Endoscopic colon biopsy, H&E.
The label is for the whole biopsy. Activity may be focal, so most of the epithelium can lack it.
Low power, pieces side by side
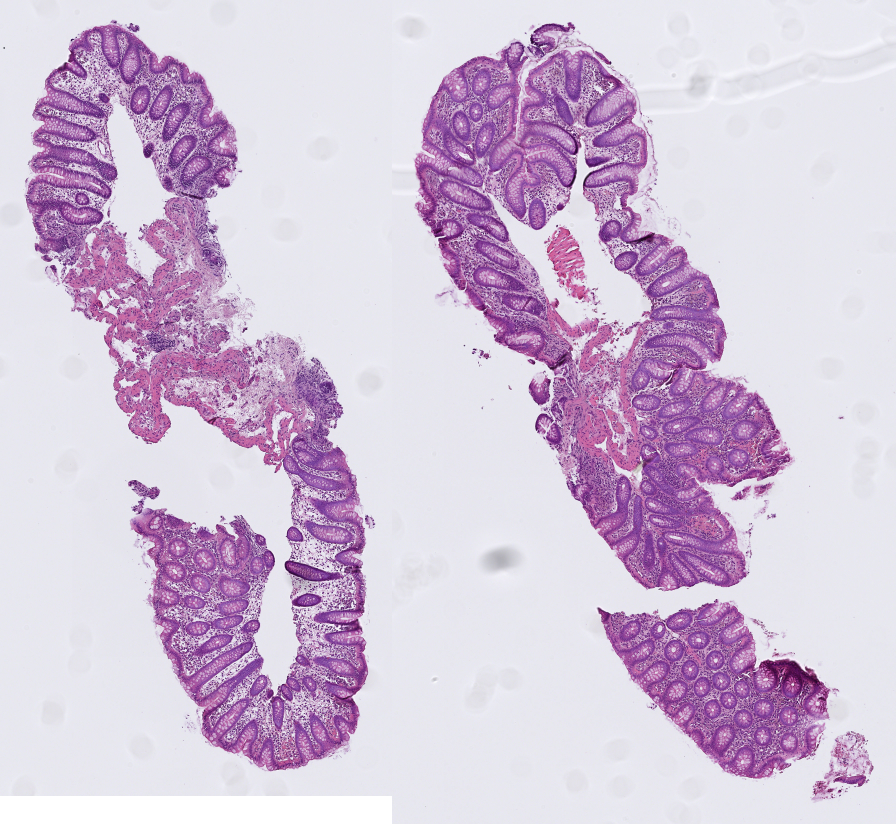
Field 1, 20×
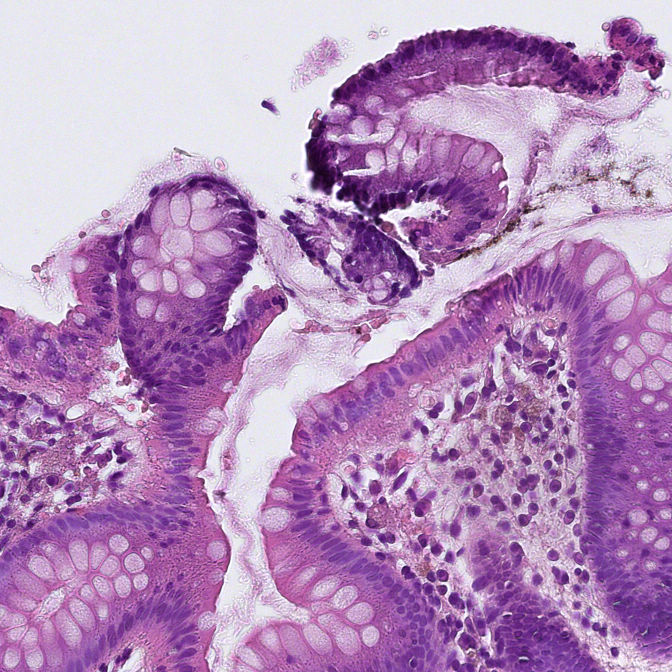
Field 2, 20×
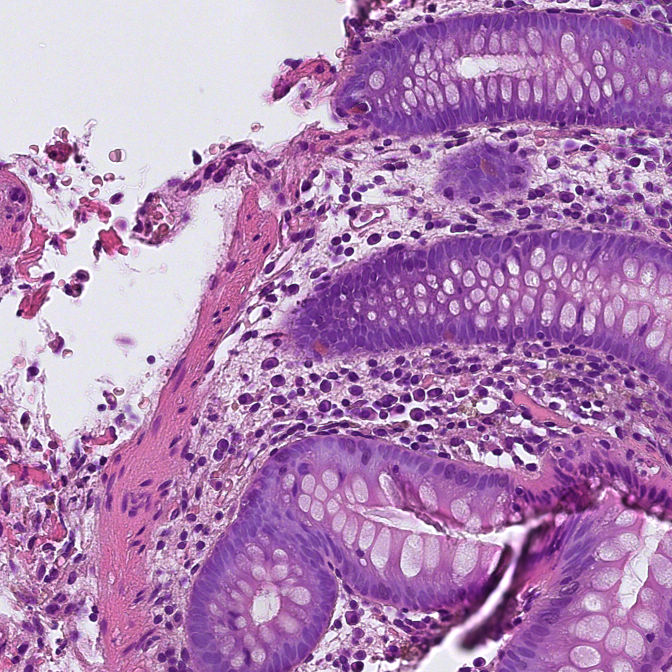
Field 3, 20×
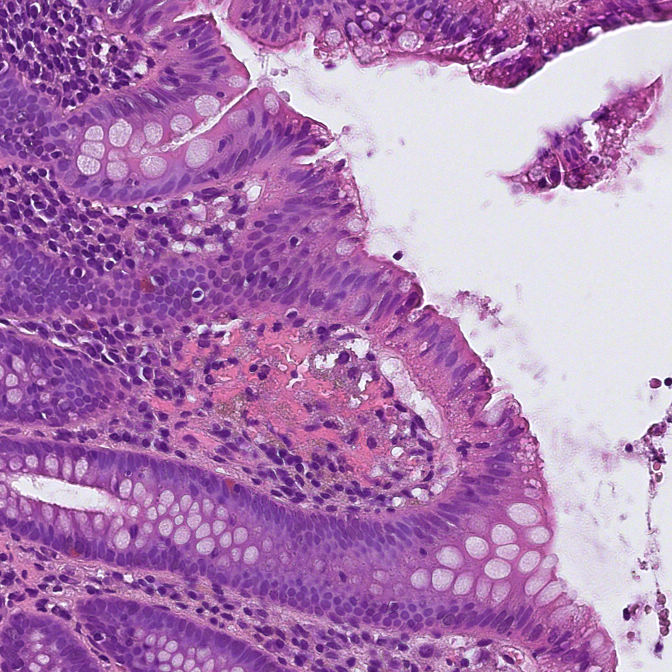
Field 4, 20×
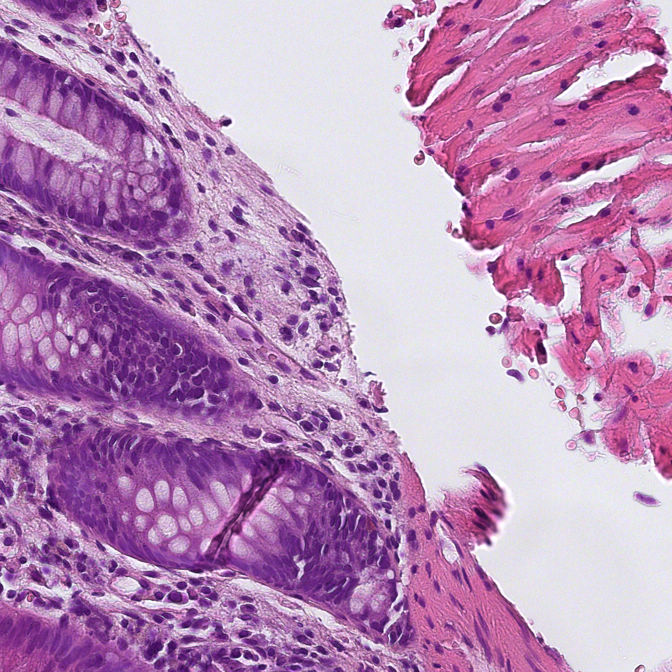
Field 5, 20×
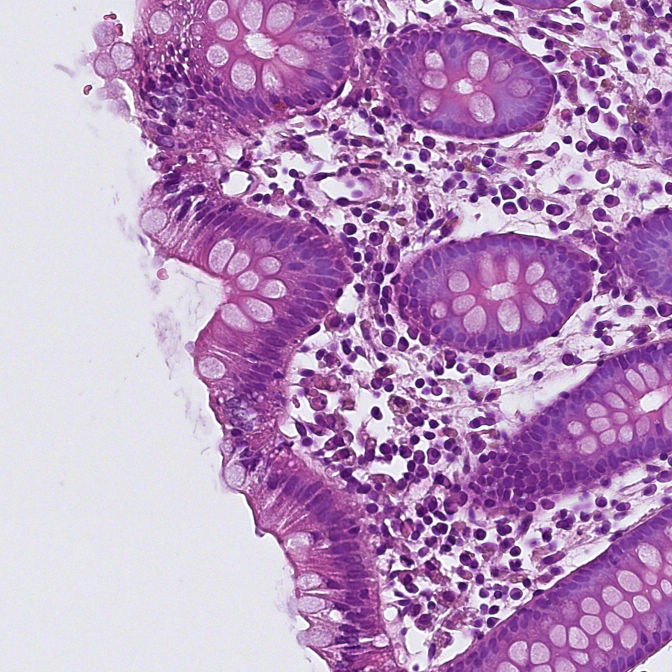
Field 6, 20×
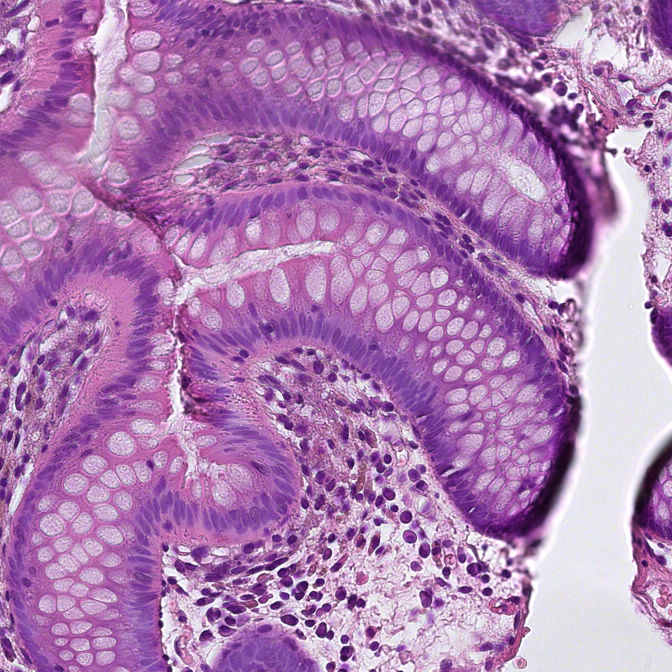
Colonic mucosa without active inflammation.